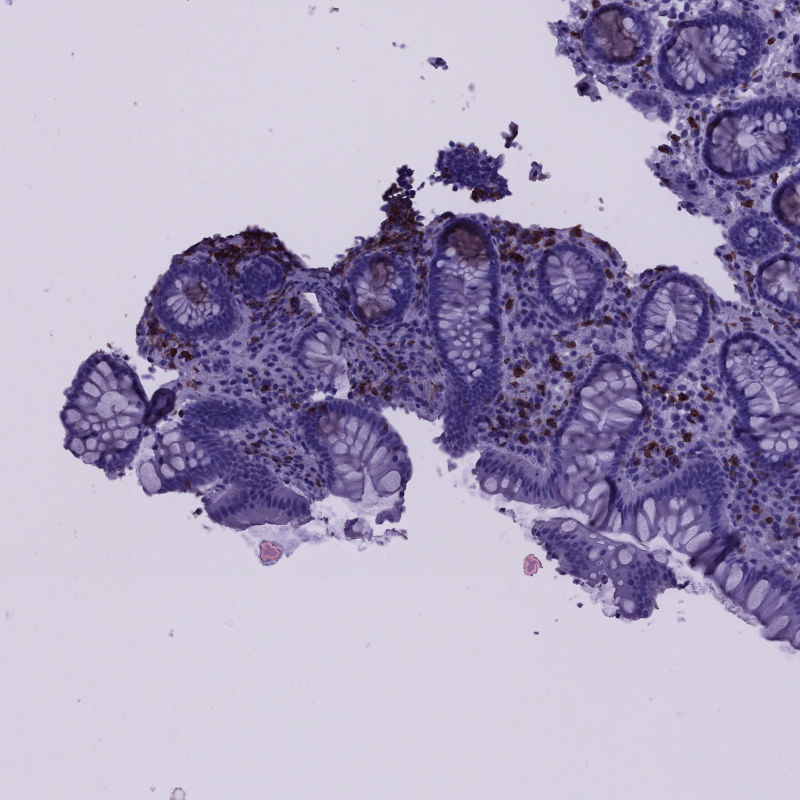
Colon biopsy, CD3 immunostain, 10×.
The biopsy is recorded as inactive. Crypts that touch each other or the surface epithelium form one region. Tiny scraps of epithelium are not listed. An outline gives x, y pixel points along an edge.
Epithelium makes up about 50% of the tissue, in 17 regions, 5 cut by the border.
Epithelium:
603,5 586,21 585,50 600,65 633,65 651,48 654,28 634,7 620,3
762,21 749,13 722,11 679,23 660,49 658,75 664,86 698,97 747,81 765,52
799,97 756,98 719,113 706,129 702,158 707,167 736,181 757,179 786,165 799,154
378,253 361,258 350,271 348,299 358,321 368,328 385,330 403,319 414,292 414,280 407,267
468,217 437,236 427,278 430,335 446,383 441,446 455,459 475,447 471,426 505,380 499,255 486,227
565,241 542,253 536,267 536,281 546,304 565,321 580,321 588,318 600,301 606,284 606,270 591,251
738,219 729,231 729,241 740,255 762,262 756,274 759,293 778,308 799,316 799,256 776,252 780,237 765,218 751,215
799,171 781,185 772,201 772,210 780,223 799,237
97,354 79,369 60,419 69,450 88,464 117,473 138,453 149,401 133,369 108,354
171,267 151,294 158,321 186,341 222,341 232,337 244,321 225,274 201,261
269,257 258,258 243,272 241,289 248,297 254,299 265,298 283,284 285,279 283,267
318,322 300,335 290,354 311,384 321,391 333,392 347,374 343,349 336,329 327,322
479,449 472,473 480,493 553,511 535,521 530,538 564,574 601,593 611,589 617,618 650,617 659,597 679,586 674,551 759,625 765,639 799,655 799,572 747,549 730,522 729,486 716,456 693,460 641,490 625,485 624,466 651,413 646,384 631,362 616,353 596,360 572,392 545,468 491,446
687,274 668,275 650,288 634,319 634,346 648,365 666,373 689,365 710,333 710,295
738,332 719,355 737,410 735,434 754,468 781,476 799,465 799,369 768,340
137,467 138,481 150,493 192,491 217,480 228,483 230,488 223,496 204,506 213,522 228,528 306,523 313,515 309,499 286,487 261,460 223,435 274,422 265,407 246,399 211,395 189,405 172,427 161,429 151,455
300,415 304,439 324,467 331,494 360,504 368,486 379,500 405,491 412,464 398,433 381,416 341,399 317,402